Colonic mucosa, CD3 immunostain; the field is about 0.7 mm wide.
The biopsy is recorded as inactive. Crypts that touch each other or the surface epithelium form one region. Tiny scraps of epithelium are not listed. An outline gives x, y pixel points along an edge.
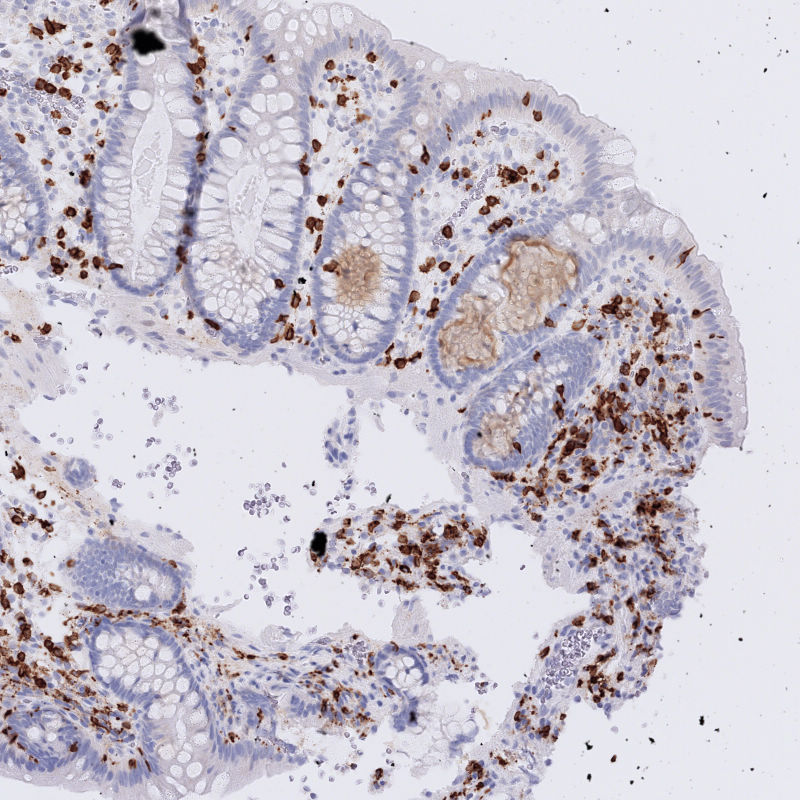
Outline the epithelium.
0,119 0,256 28,261 48,244 49,200 29,155
66,0 128,17 123,84 83,214 97,261 119,291 148,299 180,277 194,315 243,358 264,351 290,318 302,272 317,80 330,62 363,58 386,71 399,103 325,221 309,285 318,344 360,368 391,347 415,288 416,202 467,130 528,117 569,149 573,195 507,232 459,275 426,332 433,375 466,393 556,331 618,253 640,254 692,305 708,442 742,448 744,349 719,267 648,192 613,188 617,178 637,179 633,165 610,161 615,128 586,116 568,94 393,40 356,8 339,28 329,3 294,10 270,0 277,5 268,10 259,0; excluding 255,163 264,169 264,174 268,180 285,181 293,179 299,181 303,187 303,193 300,196 294,196 280,186 272,187 270,189 261,214 267,214 269,212 273,214 278,213 280,215 289,215 290,219 261,217 261,227 258,230 258,237 255,241 260,244 255,244 255,250 247,255 233,240 235,234 231,226 231,222 234,217 238,219 242,214 249,220 253,218 253,205 255,203 255,194 258,188 256,178 253,176 248,181 242,195 245,199 242,201 240,209 231,208 229,206 227,183 237,174 240,168; excluding 163,89 164,93 162,97 168,93 173,93 174,100 183,99 187,104 185,108 182,108 178,113 170,111 167,108 169,102 164,102 164,107 170,122 174,123 179,119 190,119 197,124 199,132 196,135 189,136 184,135 177,128 173,130 172,147 168,156 166,183 172,187 184,190 187,198 181,201 166,195 160,197 159,215 152,225 151,230 146,233 147,237 142,241 143,248 136,250 132,246 134,243 135,231 131,226 133,221 130,208 130,195 132,190 131,176 133,174 139,176 149,169 151,166 150,159 156,159 156,155 159,154 159,144 155,141 150,148 144,150 148,159 139,162 136,169 132,172 132,150 148,112 136,108 131,103 130,96 135,91 144,91 153,98 155,96 160,96 159,91; excluding 208,17 219,19 235,44 246,50 246,76 222,128 214,135 205,123 207,108 200,95 194,20
596,341 582,335 557,338 484,385 462,415 464,463 490,475 531,465 600,369
72,457 65,461 62,466 61,481 75,490 84,490 96,480 96,468 83,457
0,775 36,786 93,788 112,799 181,799 210,793 224,773 228,794 307,763 314,752 304,747 305,729 337,736 347,721 284,683 236,678 229,690 239,722 255,737 226,734 184,643 170,629 105,618 88,633 89,670 138,712 139,754 114,762 64,711 32,706 0,712
59,564 84,598 124,611 173,611 186,601 193,577 178,561 111,533 86,538
391,641 382,645 368,659 376,683 396,701 390,719 391,728 397,733 418,736 428,729 434,717 439,722 439,726 434,729 441,736 432,736 427,752 413,760 418,764 410,768 410,773 418,778 430,766 441,763 450,765 457,757 460,759 464,756 464,746 473,743 479,733 475,714 482,711 475,705 470,708 464,721 473,725 466,732 453,714 437,714 432,711 437,694 434,690 426,689 434,686 427,663 415,648
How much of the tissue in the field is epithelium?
About 45%.